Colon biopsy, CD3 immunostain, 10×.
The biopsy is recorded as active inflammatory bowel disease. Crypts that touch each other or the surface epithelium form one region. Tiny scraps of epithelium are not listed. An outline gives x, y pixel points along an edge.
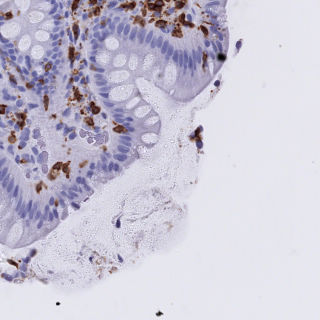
Epithelium makes up about 50% of the tissue, in 2 regions, 2 cut by the border.
Epithelium:
228,0 196,0 199,26 187,38 167,36 136,17 95,19 88,34 87,61 94,89 110,119 110,142 82,154 62,180 43,189 0,151 0,244 25,251 12,261 14,269 5,276 8,282 20,283 33,276 36,244 80,212 105,186 144,161 145,154 160,143 164,121 142,89 143,81 175,105 187,105 221,72 230,46
0,0 0,58 33,98 49,104 60,93 67,69 60,0